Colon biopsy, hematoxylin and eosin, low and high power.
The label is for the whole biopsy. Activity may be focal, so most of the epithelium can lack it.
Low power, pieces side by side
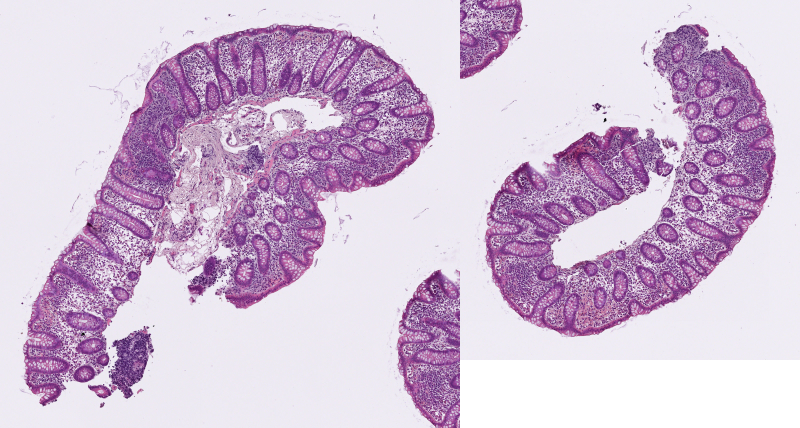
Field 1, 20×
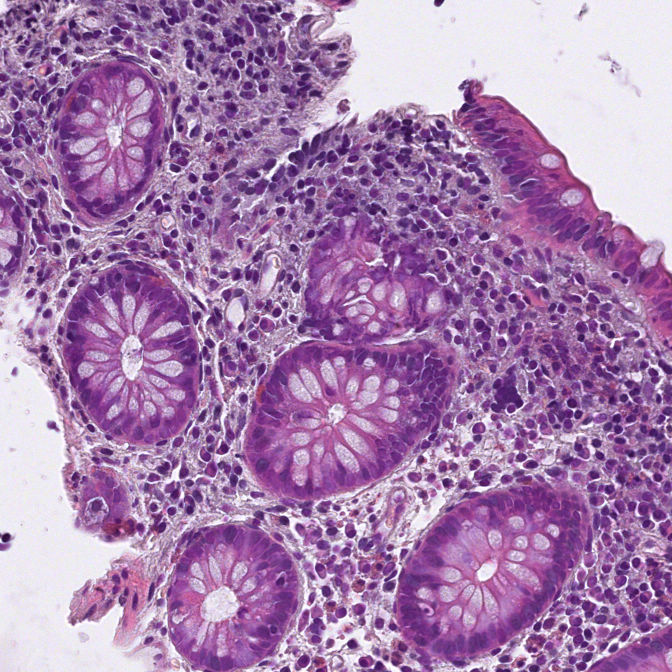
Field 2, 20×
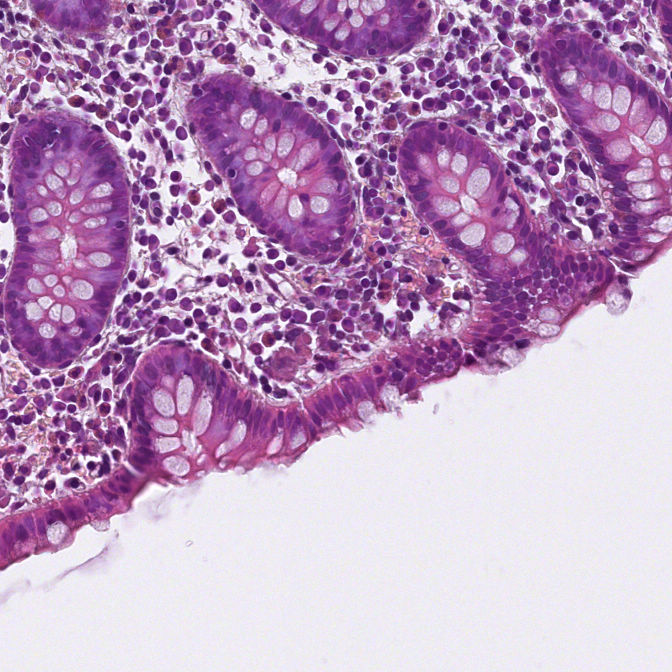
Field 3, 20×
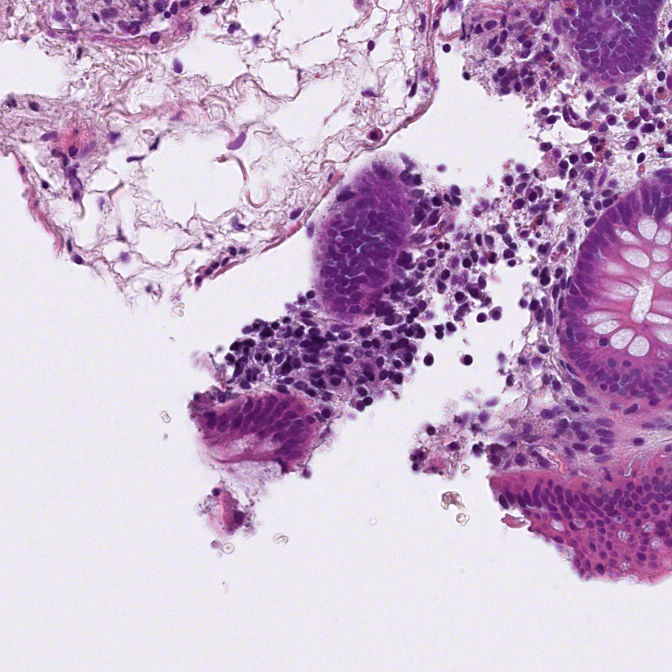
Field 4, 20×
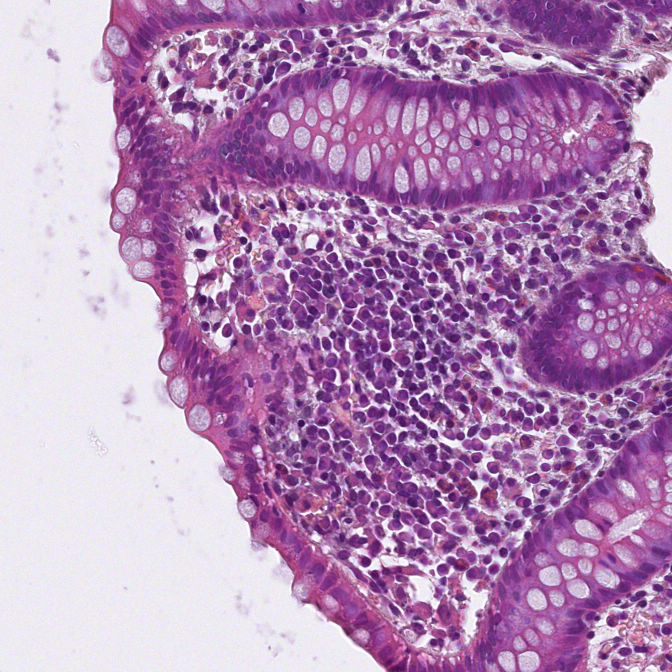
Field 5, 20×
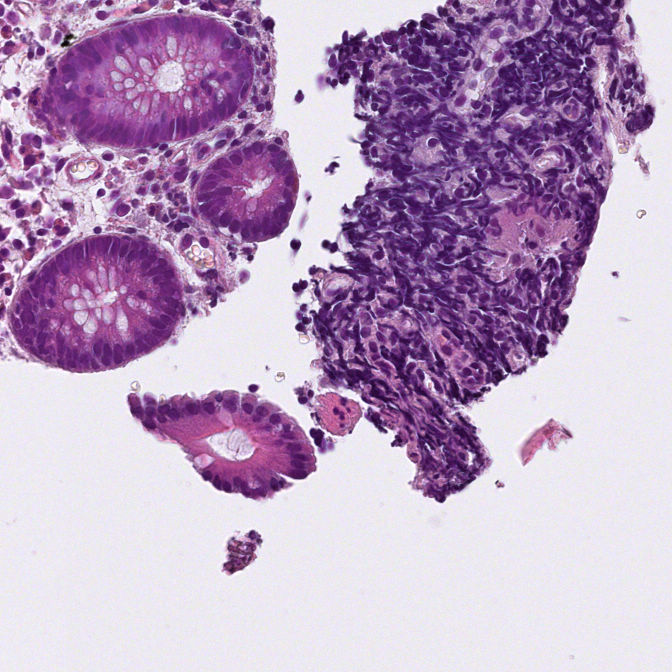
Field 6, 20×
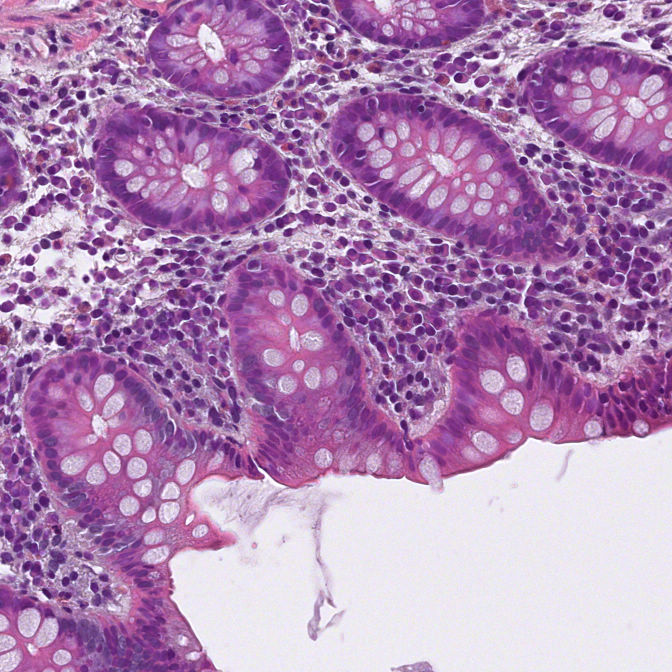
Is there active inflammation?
Colonic mucosa without active inflammation.